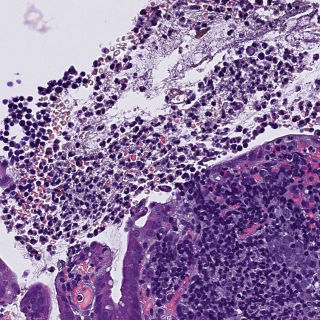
Colon biopsy, H&E, 10×.
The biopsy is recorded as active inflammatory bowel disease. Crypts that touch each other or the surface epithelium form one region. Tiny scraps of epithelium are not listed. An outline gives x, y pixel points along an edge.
Epithelium:
(163, 203) (143, 198) (129, 210) (125, 227) (127, 250) (122, 262) (117, 301) (112, 296) (112, 289) (117, 283) (111, 275) (114, 254) (107, 245) (93, 242) (73, 258) (77, 265) (91, 262) (94, 270) (91, 294) (96, 319) (142, 319) (140, 272) (152, 236) (166, 215)
(319, 137) (289, 135) (275, 139) (229, 161) (215, 165) (210, 170) (209, 177) (213, 180) (223, 178) (230, 171) (252, 168) (275, 158) (280, 153) (295, 154) (304, 148) (319, 152)
(0, 257) (0, 305) (15, 300) (20, 293) (20, 287) (16, 276)
(64, 271) (60, 271) (54, 280) (55, 295) (41, 283) (27, 290) (20, 303) (25, 319) (76, 319) (71, 307) (69, 279)
Epithelium makes up about 10% of the tissue, in 4 regions, 4 cut by the border.